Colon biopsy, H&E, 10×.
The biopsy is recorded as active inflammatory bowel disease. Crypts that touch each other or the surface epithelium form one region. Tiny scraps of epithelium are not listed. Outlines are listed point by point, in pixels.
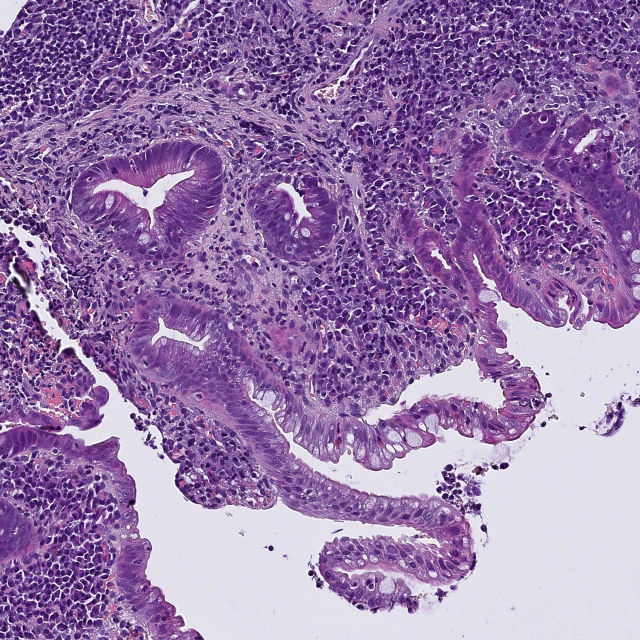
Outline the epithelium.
603,122 542,110 524,116 508,138 577,192 603,224 620,277 618,288 607,296 589,296 557,277 534,291 506,267 480,204 477,173 488,148 477,134 466,134 455,152 461,227 453,247 415,210 405,209 398,218 422,266 448,286 469,292 481,326 476,360 484,376 502,389 504,401 498,409 466,399 426,397 376,424 312,411 262,365 224,316 153,292 137,297 128,344 142,370 225,419 256,453 285,505 311,517 409,527 435,541 413,544 378,536 329,543 318,567 331,589 347,600 379,610 406,606 412,613 419,605 406,584 398,580 385,591 375,571 438,586 460,579 476,560 469,525 436,496 376,495 314,471 290,451 285,435 291,433 324,462 346,453 372,471 441,442 442,430 454,429 468,438 480,433 492,445 520,437 534,416 538,387 507,350 496,303 487,296 495,295 540,323 558,327 568,322 578,331 589,321 620,328 639,314 639,196 617,175 614,138
213,149 172,140 138,155 108,158 80,176 71,207 81,221 106,231 132,261 182,261 223,199 223,163; excluding 191,173 189,176 181,180 166,194 164,202 157,207 152,213 150,213 145,208 139,206 128,196 116,189 98,188 101,184 104,184 112,180 116,180 127,183 129,185 147,189 152,187 159,180 168,175 176,175 185,172
260,175 251,189 248,210 260,225 268,249 293,262 328,245 336,230 338,207 318,180 289,170
1,498 0,564 34,548 37,541 36,532 31,522
0,404 0,457 28,451 59,451 76,460 101,464 113,475 119,496 121,544 116,584 126,609 145,625 153,639 204,639 198,632 184,627 175,607 148,578 146,570 151,549 140,534 139,515 134,506 135,484 118,456 119,444 110,439 86,445 84,440 70,433 61,433 65,426 86,431 99,425 102,420 100,410 109,398 109,391 103,386 95,387 66,424 19,400
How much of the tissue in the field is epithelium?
About 30%.